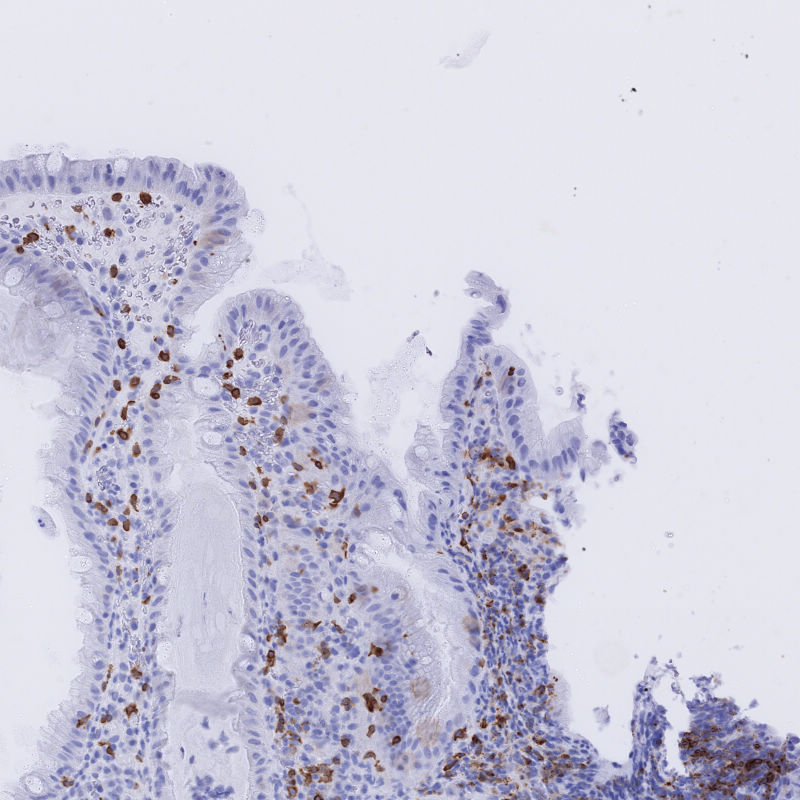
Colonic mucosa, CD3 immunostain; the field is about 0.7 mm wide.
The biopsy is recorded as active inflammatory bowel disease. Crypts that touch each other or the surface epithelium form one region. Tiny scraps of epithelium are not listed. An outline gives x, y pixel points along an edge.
Epithelium:
(0, 239) (0, 285) (75, 339) (56, 436) (39, 458) (42, 478) (54, 488) (45, 503) (62, 513) (71, 543) (79, 546) (72, 554) (91, 563) (77, 575) (83, 589) (79, 606) (92, 618) (78, 622) (84, 633) (78, 652) (81, 673) (71, 682) (70, 699) (47, 717) (48, 727) (41, 730) (44, 739) (36, 744) (39, 760) (9, 793) (13, 799) (59, 799) (81, 759) (111, 672) (117, 577) (103, 535) (87, 509) (82, 468) (100, 421) (102, 398) (114, 377) (115, 342) (106, 316) (76, 278) (47, 258)
(0, 160) (0, 201) (156, 194) (200, 216) (200, 239) (169, 302) (171, 366) (140, 409) (134, 447) (149, 476) (135, 495) (152, 524) (143, 641) (154, 696) (147, 736) (155, 799) (271, 799) (275, 782) (258, 695) (268, 641) (257, 488) (223, 393) (232, 353) (253, 328) (287, 378) (298, 450) (349, 527) (349, 599) (372, 635) (363, 683) (374, 745) (394, 772) (431, 769) (465, 727) (486, 665) (474, 600) (441, 543) (441, 519) (461, 494) (475, 371) (492, 372) (507, 441) (521, 469) (544, 483) (567, 481) (575, 468) (584, 482) (596, 476) (609, 445) (634, 460) (637, 435) (612, 417) (606, 443) (588, 439) (588, 389) (575, 383) (575, 370) (566, 410) (577, 415) (544, 432) (526, 363) (492, 336) (509, 315) (508, 296) (479, 272) (468, 293) (489, 304) (469, 320) (441, 384) (437, 413) (448, 426) (439, 439) (420, 423) (404, 456) (409, 477) (424, 486) (413, 510) (391, 462) (356, 430) (345, 399) (352, 392) (292, 297) (265, 287) (233, 296) (214, 340) (195, 358) (184, 351) (197, 331) (186, 320) (251, 261) (242, 236) (250, 209) (232, 172) (157, 155) (57, 159) (50, 151); excluding (171, 706) (187, 705) (201, 712) (203, 717) (200, 725) (205, 730) (210, 728) (210, 722) (213, 719) (232, 719) (232, 729) (238, 739) (236, 744) (230, 745) (223, 734) (203, 743) (204, 749) (212, 755) (214, 766) (222, 770) (222, 776) (216, 776) (211, 768) (195, 770) (184, 783) (180, 785) (176, 783) (176, 763) (172, 759) (174, 751) (168, 744) (169, 738) (166, 729) (170, 721) (169, 711); excluding (216, 507) (234, 515) (240, 527) (244, 622) (230, 667) (235, 685) (214, 696) (179, 692) (176, 674) (158, 662) (157, 648) (179, 639) (184, 617) (172, 607) (175, 554) (184, 534) (206, 527); excluding (200, 464) (209, 465) (213, 469) (219, 485) (215, 489) (211, 490) (208, 495) (199, 489) (199, 483) (196, 481) (198, 473) (197, 467)
(293, 545) (279, 562) (280, 596) (295, 665) (300, 671) (310, 671) (322, 632) (325, 573) (308, 548)
Epithelium makes up about 45% of the tissue, in 3 regions, 2 cut by the border.